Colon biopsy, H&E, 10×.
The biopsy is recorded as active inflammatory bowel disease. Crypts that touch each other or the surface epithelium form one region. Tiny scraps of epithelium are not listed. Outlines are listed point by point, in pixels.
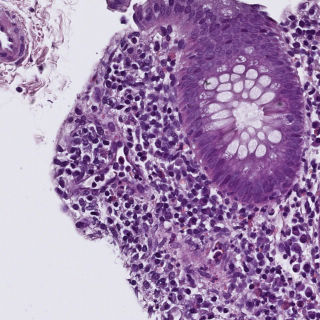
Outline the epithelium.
107,0 132,9 136,37 160,26 181,36 182,124 214,185 247,205 276,202 298,175 307,127 276,22 238,0
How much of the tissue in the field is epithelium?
About 30%.